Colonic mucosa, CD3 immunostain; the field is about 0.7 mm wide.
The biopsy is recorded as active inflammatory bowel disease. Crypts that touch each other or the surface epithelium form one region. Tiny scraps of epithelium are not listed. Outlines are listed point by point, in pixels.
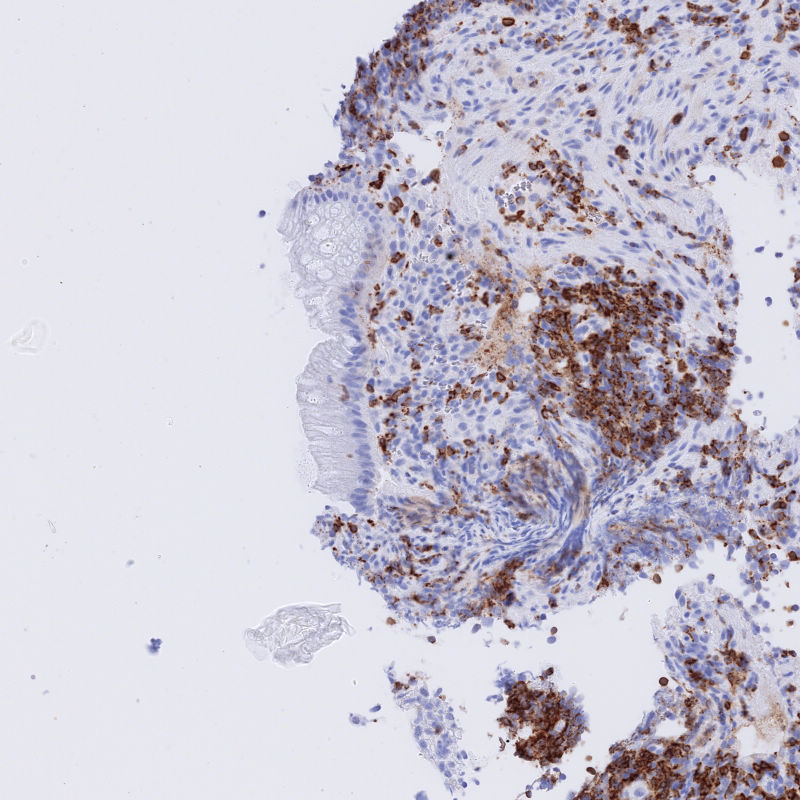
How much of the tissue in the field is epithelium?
About 5%.
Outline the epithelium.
305,187 288,202 277,231 292,242 290,271 300,277 294,290 307,291 296,297 309,322 336,338 312,350 295,399 318,469 313,487 372,519 380,512 381,474 366,411 372,352 366,311 384,268 384,206 346,185